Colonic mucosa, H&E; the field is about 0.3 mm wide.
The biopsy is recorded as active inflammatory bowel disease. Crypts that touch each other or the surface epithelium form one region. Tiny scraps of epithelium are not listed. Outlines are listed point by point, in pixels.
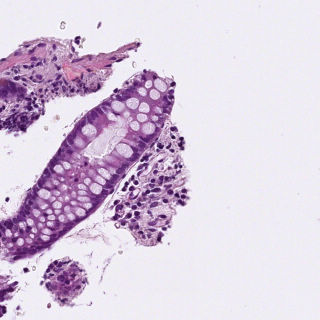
Epithelium makes up about 45% of the tissue, in 3 regions, 2 cut by the border.
Epithelium:
(0, 79) (0, 100) (21, 100) (27, 96) (27, 91) (20, 84) (8, 79)
(169, 82) (145, 71) (75, 124) (19, 209) (0, 220) (0, 257) (49, 249) (104, 203) (159, 137) (175, 99); excluding (123, 131) (124, 134) (122, 136) (114, 135) (109, 141) (110, 151) (101, 159) (95, 158) (93, 160) (90, 160) (85, 155) (87, 147) (92, 144) (96, 139) (99, 138) (106, 130)
(56, 259) (47, 266) (41, 283) (60, 305) (66, 306) (82, 291) (88, 280) (77, 262) (70, 259)